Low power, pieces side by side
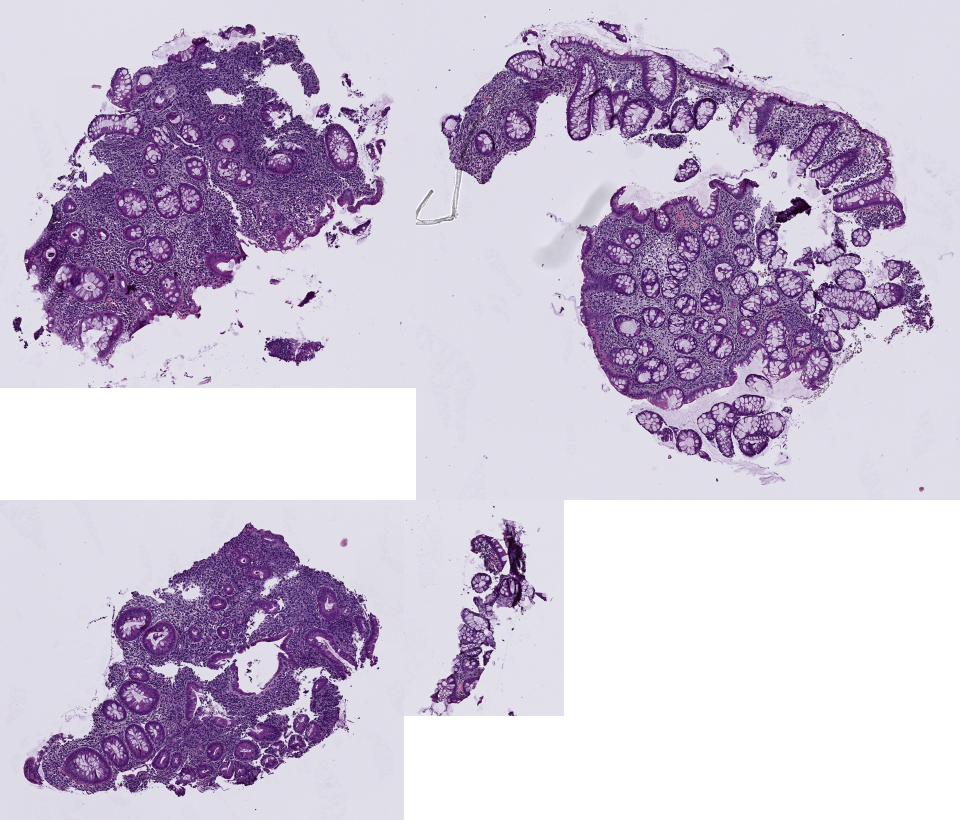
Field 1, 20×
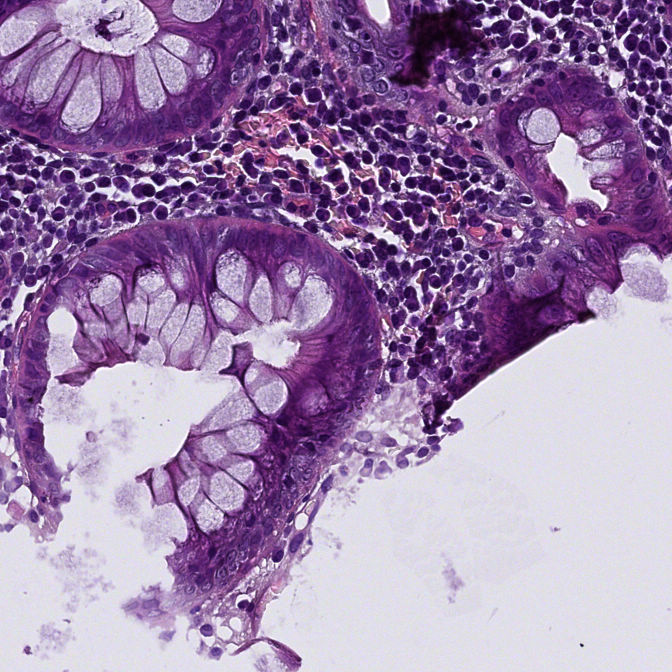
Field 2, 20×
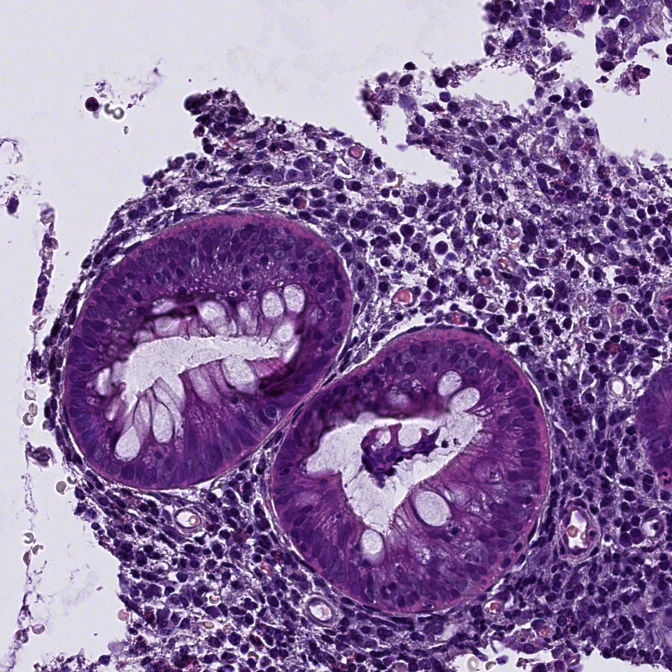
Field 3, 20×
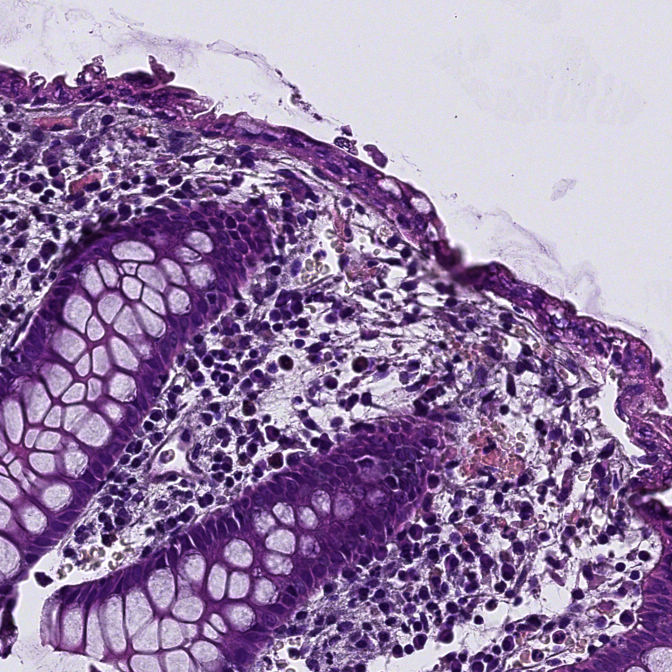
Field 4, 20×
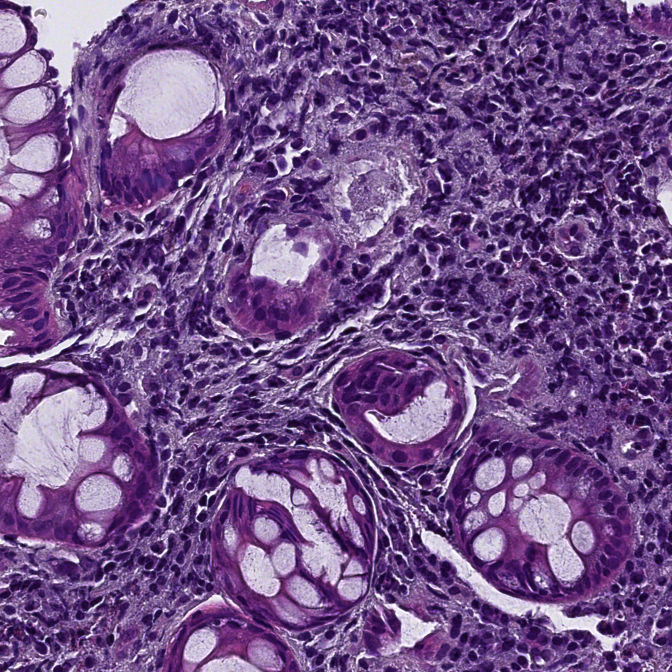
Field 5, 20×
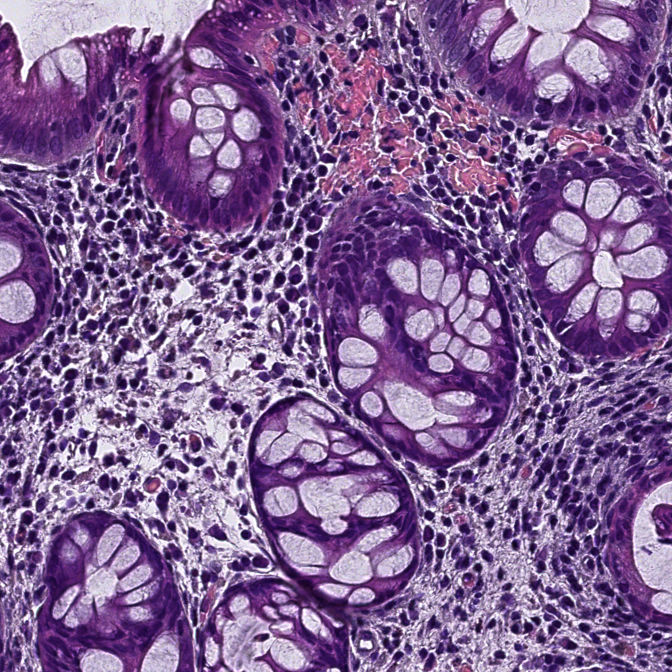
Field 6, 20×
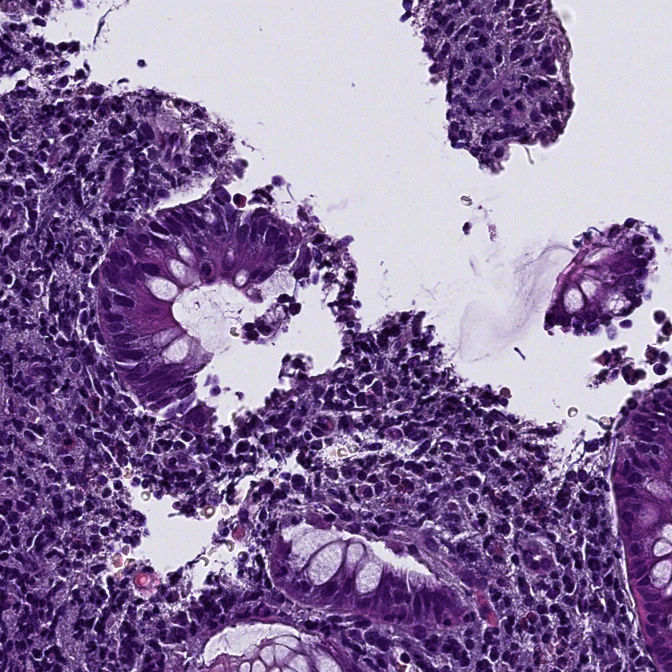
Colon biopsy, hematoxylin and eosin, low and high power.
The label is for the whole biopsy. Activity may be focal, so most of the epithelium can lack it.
Active colitis: neutrophils are present within the epithelium.